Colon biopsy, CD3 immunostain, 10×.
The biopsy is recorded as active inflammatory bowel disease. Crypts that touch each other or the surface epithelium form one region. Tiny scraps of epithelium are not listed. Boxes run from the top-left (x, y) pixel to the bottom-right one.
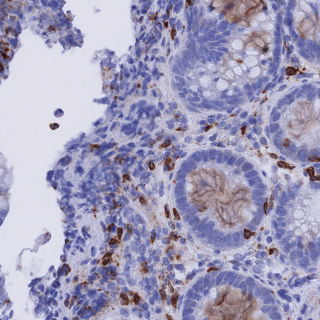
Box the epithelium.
(171, 0) to (282, 111)
(268, 84) to (319, 162)
(284, 0) to (319, 64)
(0, 154) to (14, 230)
(173, 149) to (267, 250)
(273, 177) to (319, 268)
(0, 267) to (16, 319)
(182, 268) to (283, 319)
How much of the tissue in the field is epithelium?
About 35%.